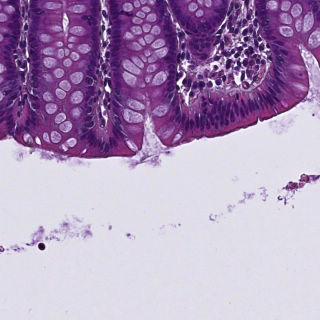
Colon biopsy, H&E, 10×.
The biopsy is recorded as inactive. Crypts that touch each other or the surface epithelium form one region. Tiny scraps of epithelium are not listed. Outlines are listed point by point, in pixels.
Epithelium makes up about 75% of the tissue, in 1 region, 1 cut by the border.
Epithelium:
(0, 141) (61, 157) (129, 158) (142, 149) (149, 124) (172, 149) (279, 115) (307, 99) (309, 67) (319, 68) (319, 0) (255, 0) (269, 49) (266, 76) (250, 90) (208, 90) (189, 101) (179, 89) (171, 17) (202, 61) (213, 51) (230, 0) (107, 0) (111, 94) (104, 126) (98, 119) (101, 0) (30, 0) (29, 102) (23, 107) (16, 67) (21, 0) (0, 0)